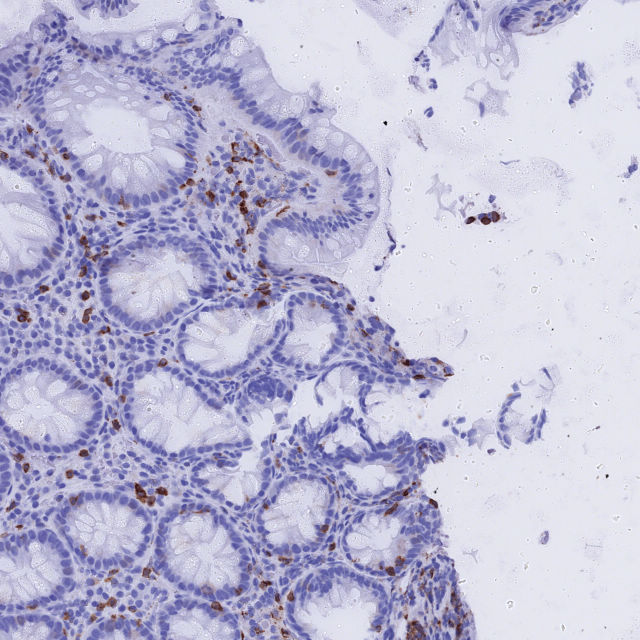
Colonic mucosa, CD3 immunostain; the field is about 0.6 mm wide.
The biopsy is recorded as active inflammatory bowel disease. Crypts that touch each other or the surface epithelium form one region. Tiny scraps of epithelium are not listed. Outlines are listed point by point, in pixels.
Epithelium makes up about 60% of the tissue, in 8 regions, 7 cut by the border.
Epithelium:
2,44 0,116 24,118 110,206 153,207 192,184 213,115 265,133 288,159 318,172 326,194 264,223 254,243 258,267 277,280 346,288 333,273 368,243 383,213 380,166 332,122 337,106 320,82 283,87 243,20 222,17 216,0 190,0 180,18 140,27 130,23 138,0 70,0 71,10 48,1; excluding 89,108 101,103 104,106 118,105 125,111 134,112 145,120 150,136 150,149 122,152 103,144 90,147 87,141 93,136 93,132 85,120
430,44 438,56 445,57 450,41 469,49 479,35 492,32 497,43 494,47 484,46 482,50 486,55 501,54 505,48 514,53 514,37 530,34 536,13 554,0 500,0 480,15 469,0 451,0
0,149 0,168 25,184 23,188 1,185 0,205 24,209 37,219 32,231 17,234 15,247 4,241 0,246 0,285 16,287 40,278 53,268 66,246 65,225 58,191 44,170
123,243 100,264 98,288 104,307 124,326 149,332 189,311 176,335 176,352 198,374 231,377 269,354 279,367 314,382 317,404 324,404 320,388 332,396 339,389 355,399 356,407 343,399 337,411 315,426 304,417 296,427 310,457 335,470 354,497 395,502 361,510 348,522 340,547 349,563 319,569 288,593 287,625 301,639 331,639 305,617 313,606 340,609 357,592 363,603 374,606 368,628 371,639 383,639 392,603 382,581 401,575 424,557 444,526 440,506 431,498 397,500 431,464 443,463 448,455 457,457 455,448 461,447 461,440 481,449 493,434 506,450 513,438 526,445 541,440 542,409 523,421 523,414 512,407 522,397 522,384 514,381 494,419 480,417 462,430 459,426 466,422 465,416 447,416 440,424 450,434 414,438 401,428 387,438 370,414 383,405 382,396 402,396 412,383 354,359 336,359 349,337 348,320 336,302 313,291 300,291 283,301 277,312 279,298 264,292 196,309 200,300 215,294 219,284 216,265 200,243 185,234 147,234; excluding 385,474 379,477 376,480 376,485 373,488 371,488 365,485 361,485 352,475 351,471 347,468 353,467 361,470 367,466 380,465 385,469; excluding 330,325 332,330 327,335 328,347 325,349 324,344 318,349 318,352 314,354 314,349 307,341 303,340 303,336 308,332 316,330 323,324; excluding 205,315 210,315 215,322 225,328 231,335 236,334 246,321 252,319 257,321 248,340 245,351 238,359 228,360 221,352 211,357 196,359 188,354 187,350 193,346 200,346 208,349 216,348 214,341 205,340 199,336 203,331 212,332 214,330 212,325 203,318; excluding 190,269 189,279 179,269 169,273 166,276 172,285 172,289 168,297 162,298 158,301 150,298 145,304 141,305 137,301 137,285 133,282 124,283 120,280 121,275 137,275 145,273 157,263 162,262 169,254 172,255 174,261 177,264 188,267
27,359 0,380 1,432 40,454 68,455 85,447 103,418 100,394 56,359; excluding 15,398 18,396 23,404 28,405 30,402 26,393 30,388 34,388 39,398 46,401 67,422 61,423 49,415 40,421 44,426 42,431 37,427 32,430 29,430 25,426 16,427 10,423 10,417 16,412 14,406
127,371 119,399 135,442 173,464 190,462 192,484 237,513 255,509 258,535 274,555 303,555 322,544 333,530 338,506 333,483 304,472 274,483 270,436 257,446 249,429 254,415 292,406 296,392 289,383 262,375 230,410 164,360 147,360; excluding 221,417 219,422 215,420 202,430 193,441 178,449 173,449 168,445 168,426 155,408 170,401 180,406 185,401 189,400 191,402 191,409 188,415 190,418 193,418 199,410 211,416 217,414
0,540 0,639 70,639 61,622 34,610 73,592 77,563 95,572 128,571 151,546 157,574 206,601 184,598 165,606 158,615 159,638 140,621 118,617 100,623 86,639 243,639 237,617 220,603 249,589 250,552 233,524 208,503 176,503 155,524 125,492 83,490 56,510 54,531 29,529
0,448 0,510 13,484 13,464 9,456